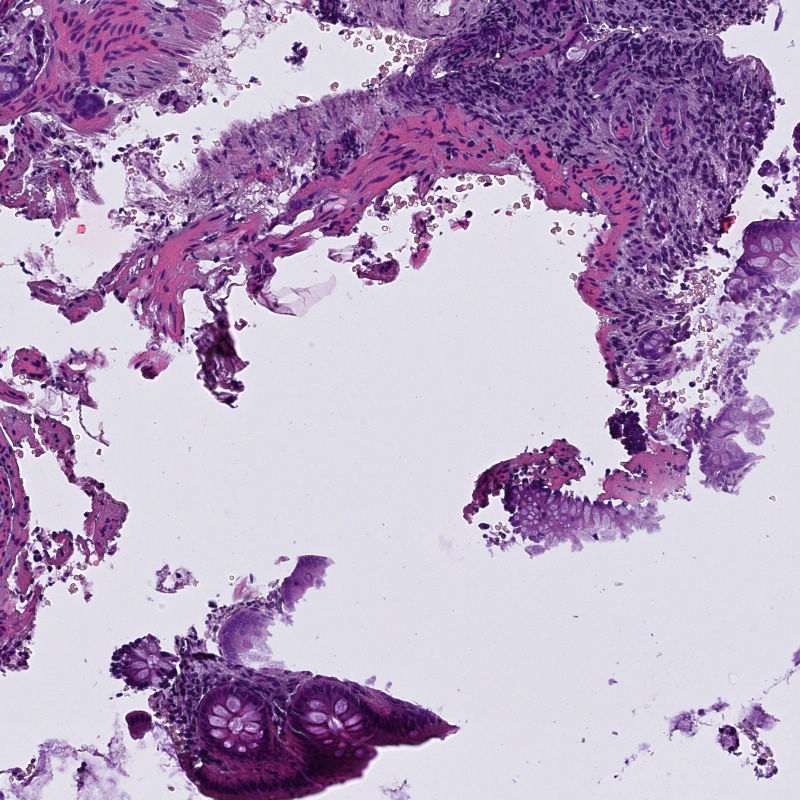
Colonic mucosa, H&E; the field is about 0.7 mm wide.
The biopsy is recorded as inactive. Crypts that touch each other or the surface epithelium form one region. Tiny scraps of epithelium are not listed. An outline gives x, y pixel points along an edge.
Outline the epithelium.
18,65 0,65 0,107 18,98 28,86 27,76
96,93 85,93 76,100 74,110 78,115 88,119 101,112 104,108 104,99
799,161 794,178 797,194 789,199 793,219 751,224 743,236 743,252 725,282 736,307 782,317 783,334 793,330 799,320
654,328 649,330 639,340 637,353 646,362 662,363 674,351 674,334 668,328
740,378 734,380 717,414 706,424 694,427 690,434 691,440 699,446 700,468 707,483 727,494 733,494 745,476 765,458 762,454 745,451 735,437 743,434 749,442 761,444 766,437 764,431 771,427 769,420 775,414 764,397 749,395
505,489 504,507 513,529 533,542 602,527 621,531 628,523 628,515 609,503 570,495 551,479 522,479
153,636 139,638 118,649 112,656 112,675 138,690 165,687 176,674 177,660 163,650
268,615 243,610 235,613 224,624 219,634 219,644 228,667 236,671 241,670 245,666 246,656 263,643 271,622
326,558 319,555 301,557 293,572 283,581 279,603 291,608 324,574 328,566
136,711 129,714 126,720 131,735 135,738 140,738 149,732 152,728 152,721 149,715 145,712
449,725 428,710 385,710 323,678 299,690 279,730 261,697 232,684 212,691 198,716 203,742 231,769 210,772 186,753 177,763 214,799 296,799 349,780 376,747 438,739
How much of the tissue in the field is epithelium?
About 15%.